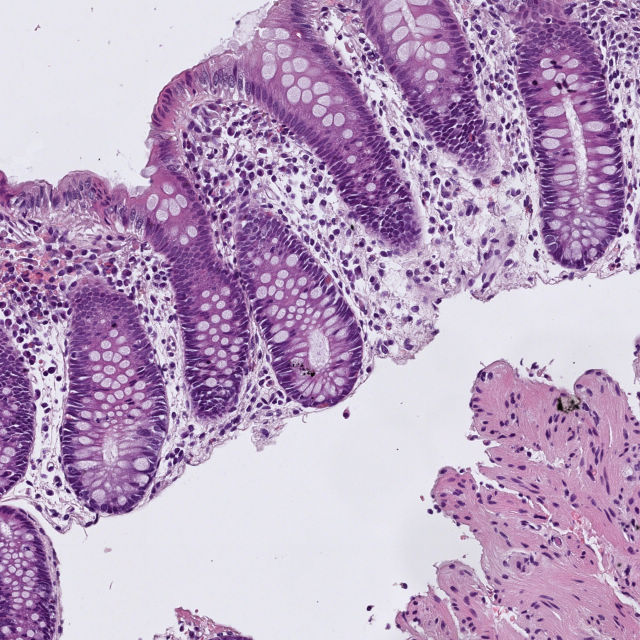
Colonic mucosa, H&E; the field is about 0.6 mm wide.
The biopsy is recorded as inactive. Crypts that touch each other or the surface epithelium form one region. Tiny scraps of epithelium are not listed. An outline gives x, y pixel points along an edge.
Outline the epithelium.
447,0 281,0 260,25 267,37 257,34 249,46 212,56 162,90 148,135 149,185 141,192 90,171 73,172 56,185 15,182 0,171 0,206 24,220 81,216 133,230 165,259 183,341 183,377 200,422 225,417 249,372 253,342 245,292 283,390 306,408 333,407 351,394 363,366 354,311 291,228 255,202 243,204 235,220 233,273 218,256 210,218 182,166 177,131 185,112 206,96 265,110 323,162 349,216 398,254 420,247 424,223 381,123 316,22 328,5 356,14 427,140 469,176 484,180 497,155 469,44
501,0 520,36 514,68 538,168 543,243 557,263 581,270 614,242 626,203 607,72 565,15 566,0
0,327 1,499 23,481 36,439 37,408 29,372 9,335
88,277 70,298 62,469 85,506 118,516 136,507 155,479 169,400 137,307
1,505 0,639 55,639 57,610 43,540 27,512
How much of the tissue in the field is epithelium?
About 45%.